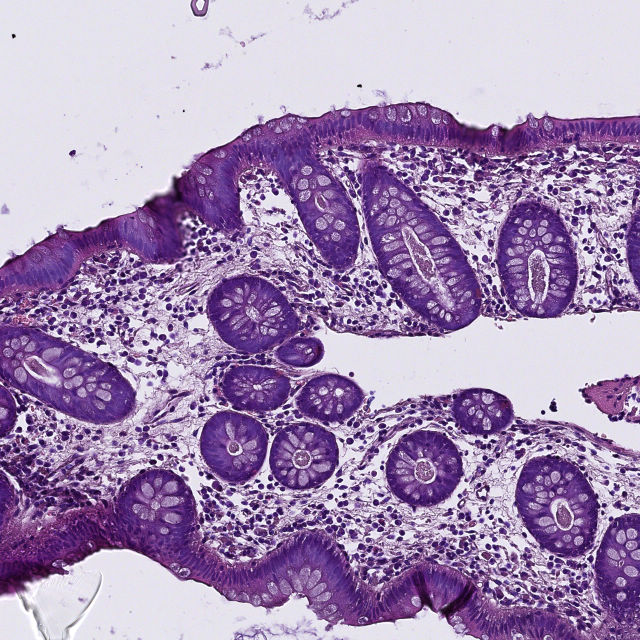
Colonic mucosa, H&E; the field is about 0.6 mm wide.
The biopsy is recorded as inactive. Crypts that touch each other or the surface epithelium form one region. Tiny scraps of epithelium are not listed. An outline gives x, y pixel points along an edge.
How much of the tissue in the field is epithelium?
About 45%.
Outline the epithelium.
(639, 115) (573, 119) (545, 115) (512, 127) (477, 127) (425, 102) (343, 108) (319, 117) (287, 114) (255, 125) (201, 155) (169, 192) (136, 211) (82, 231) (59, 230) (0, 268) (0, 301) (14, 293) (58, 289) (93, 255) (130, 251) (153, 265) (174, 262) (184, 251) (185, 214) (195, 214) (224, 233) (239, 229) (243, 223) (239, 178) (254, 169) (268, 171) (278, 179) (318, 251) (332, 267) (342, 270) (357, 258) (360, 224) (344, 186) (323, 162) (324, 151) (348, 148) (356, 142) (466, 149) (502, 157) (590, 144) (639, 147)
(369, 165) (362, 178) (363, 212) (382, 276) (430, 324) (445, 331) (468, 327) (481, 314) (483, 297) (458, 241) (407, 184) (381, 163)
(526, 200) (510, 211) (500, 231) (498, 272) (512, 309) (529, 318) (552, 319) (574, 298) (579, 279) (576, 247) (557, 210) (539, 200)
(638, 210) (632, 216) (629, 223) (629, 230) (626, 237) (626, 257) (630, 273) (639, 293) (639, 210)
(0, 327) (0, 379) (61, 413) (97, 425) (120, 422) (135, 410) (134, 388) (109, 362) (33, 325)
(210, 295) (207, 302) (210, 322) (230, 346) (251, 354) (266, 352) (277, 346) (277, 357) (286, 365) (298, 369) (315, 365) (324, 356) (325, 350) (319, 339) (294, 336) (301, 325) (300, 319) (281, 291) (263, 278) (248, 274) (234, 276) (223, 281)
(222, 383) (224, 395) (234, 406) (260, 414) (279, 408) (287, 400) (291, 384) (276, 369) (257, 365) (235, 366)
(323, 373) (307, 383) (297, 404) (305, 415) (324, 423) (337, 424) (351, 417) (359, 409) (365, 396) (359, 385) (346, 376)
(0, 472) (0, 587) (64, 576) (68, 566) (101, 550) (133, 550) (176, 577) (202, 583) (238, 603) (272, 609) (292, 596) (305, 598) (321, 619) (335, 625) (392, 623) (432, 610) (477, 639) (639, 639) (587, 637) (552, 613) (498, 608) (470, 579) (437, 564) (420, 564) (387, 587) (371, 588) (320, 531) (298, 534) (261, 559) (226, 562) (199, 532) (190, 488) (163, 468) (149, 468) (132, 478) (112, 508) (61, 514) (42, 525) (13, 525) (17, 500)
(0, 384) (0, 438) (13, 429) (18, 418) (18, 410) (10, 392)
(200, 437) (200, 452) (208, 467) (233, 484) (251, 480) (268, 461) (283, 487) (304, 492) (330, 479) (340, 461) (333, 433) (306, 422) (280, 430) (270, 445) (266, 430) (256, 420) (222, 411) (206, 423)
(419, 430) (404, 436) (390, 452) (385, 473) (396, 497) (414, 508) (429, 509) (450, 498) (464, 475) (464, 464) (458, 448) (447, 436)
(463, 390) (452, 406) (452, 415) (460, 427) (470, 434) (487, 437) (510, 424) (514, 409) (504, 395) (486, 387)
(532, 459) (516, 484) (518, 515) (544, 549) (566, 558) (584, 555) (599, 526) (598, 497) (572, 462) (558, 456)
(639, 514) (617, 518) (596, 555) (595, 589) (603, 608) (617, 619) (639, 612)